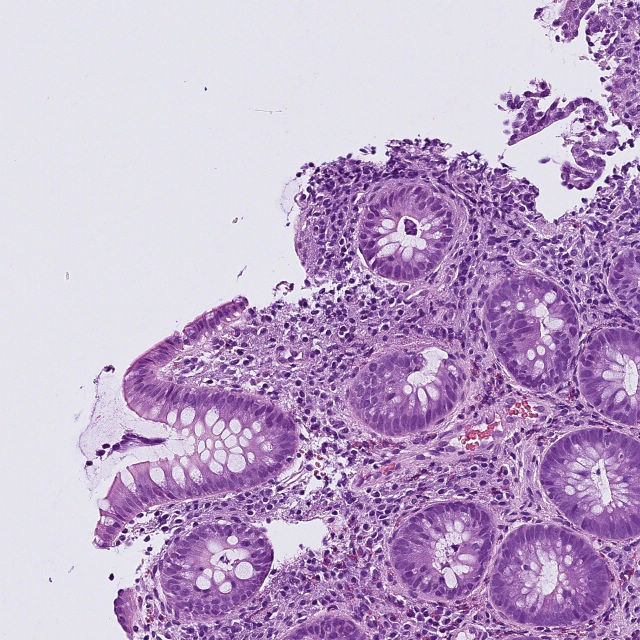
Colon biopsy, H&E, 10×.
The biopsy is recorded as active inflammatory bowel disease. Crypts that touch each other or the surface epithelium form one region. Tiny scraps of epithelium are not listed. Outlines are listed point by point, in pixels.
Epithelium:
(595, 0) (568, 0) (551, 25) (556, 29) (560, 28) (560, 34) (570, 42) (578, 36) (580, 22)
(424, 186) (390, 188) (366, 209) (358, 242) (368, 266) (379, 276) (414, 281) (431, 273) (448, 252) (458, 218) (448, 201); excluding (391, 235) (397, 232) (399, 222) (402, 221) (404, 225) (404, 232) (407, 235) (413, 237) (419, 235) (420, 238) (425, 242) (426, 246) (423, 249) (413, 246) (411, 248) (411, 253) (408, 256) (405, 256) (405, 248) (399, 241) (392, 240)
(633, 249) (617, 260) (611, 271) (609, 285) (623, 307) (633, 309) (639, 314) (639, 249)
(246, 300) (233, 300) (203, 314) (148, 350) (128, 369) (122, 389) (129, 408) (145, 420) (180, 433) (187, 431) (194, 439) (194, 450) (171, 460) (136, 463) (128, 470) (132, 478) (129, 484) (120, 475) (112, 481) (94, 532) (99, 548) (108, 549) (130, 522) (154, 506) (247, 489) (275, 478) (293, 464) (298, 429) (282, 408) (252, 394) (179, 385) (163, 375) (188, 346) (237, 320) (246, 309)
(452, 358) (441, 361) (429, 382) (415, 384) (408, 378) (425, 367) (422, 356) (402, 351) (382, 356) (360, 373) (347, 392) (351, 410) (364, 425) (390, 437) (431, 427) (466, 394) (465, 370)
(513, 277) (486, 303) (488, 337) (514, 380) (540, 393) (567, 377) (580, 325) (572, 302) (555, 283) (536, 275)
(604, 330) (581, 354) (582, 392) (607, 417) (639, 426) (639, 332)
(112, 453) (117, 452) (121, 454) (126, 452) (132, 446) (153, 447) (164, 444) (165, 439) (162, 437) (147, 438) (137, 434) (126, 434) (111, 446)
(483, 506) (460, 500) (440, 502) (401, 527) (394, 537) (391, 559) (409, 590) (432, 600) (450, 601) (467, 595) (479, 584) (496, 537) (493, 518)
(558, 441) (539, 471) (550, 501) (600, 538) (638, 536) (639, 442) (608, 428) (585, 428)
(121, 589) (116, 593) (113, 600) (113, 613) (116, 617) (116, 621) (128, 638) (132, 638) (134, 636) (133, 620) (137, 611) (135, 594) (129, 588)
(265, 535) (240, 522) (206, 523) (178, 539) (160, 565) (169, 608) (189, 620) (216, 619) (250, 601) (275, 556)
(282, 639) (368, 639) (356, 624) (336, 615) (315, 618)
(507, 538) (492, 570) (489, 595) (509, 619) (525, 626) (563, 627) (599, 613) (611, 594) (613, 575) (587, 541) (556, 525) (522, 526); excluding (542, 557) (547, 561) (554, 561) (557, 566) (557, 582) (554, 589) (548, 594) (544, 594) (542, 588) (538, 585) (544, 567) (541, 562)
Epithelium makes up about 35% of the tissue, in 14 regions, 6 cut by the border.